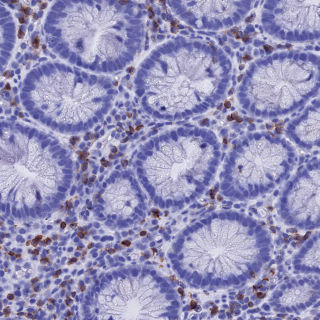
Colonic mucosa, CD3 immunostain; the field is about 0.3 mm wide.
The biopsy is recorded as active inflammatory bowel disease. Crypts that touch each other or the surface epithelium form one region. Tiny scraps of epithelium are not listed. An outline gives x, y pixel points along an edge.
Epithelium:
2,121 0,212 18,220 47,217 61,206 71,187 71,155 59,141 36,128
0,3 0,73 9,61 16,42 15,22
133,0 57,0 44,23 46,38 73,66 50,62 26,76 20,97 33,118 64,133 80,133 104,117 114,90 97,74 124,68 144,40 143,17
214,135 200,128 181,127 149,140 137,152 133,171 116,170 98,187 93,197 97,222 113,229 142,223 148,197 165,209 180,209 196,200 211,183 219,164
222,51 184,38 158,47 142,63 134,81 143,108 155,117 174,120 214,106 225,95 230,81 231,64
169,0 170,6 180,18 193,26 207,30 217,30 238,23 249,11 253,0
254,62 238,88 240,105 261,118 300,110 287,127 288,136 303,148 319,147 319,57 288,51
266,0 261,21 269,34 289,42 319,39 319,0
264,227 240,212 214,212 178,235 170,261 177,274 194,287 241,285 254,278 270,258 271,240
250,133 232,147 222,172 221,190 231,199 250,200 283,183 278,212 284,223 318,230 293,258 299,275 284,282 270,300 278,312 298,313 319,299 319,158 291,177 294,153 288,143 270,132
180,302 161,273 131,265 92,279 81,300 82,319 179,319
Epithelium makes up about 60% of the tissue, in 11 regions, 8 cut by the border.